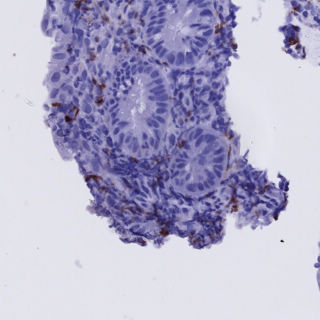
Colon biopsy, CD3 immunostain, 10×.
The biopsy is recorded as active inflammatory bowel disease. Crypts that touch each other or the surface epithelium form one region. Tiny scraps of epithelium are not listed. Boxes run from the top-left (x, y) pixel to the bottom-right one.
Epithelium:
(106, 56) to (172, 156)
(145, 0) to (216, 66)
(169, 126) to (230, 196)
Epithelium makes up about 25% of the tissue, in 3 regions, 1 cut by the border.